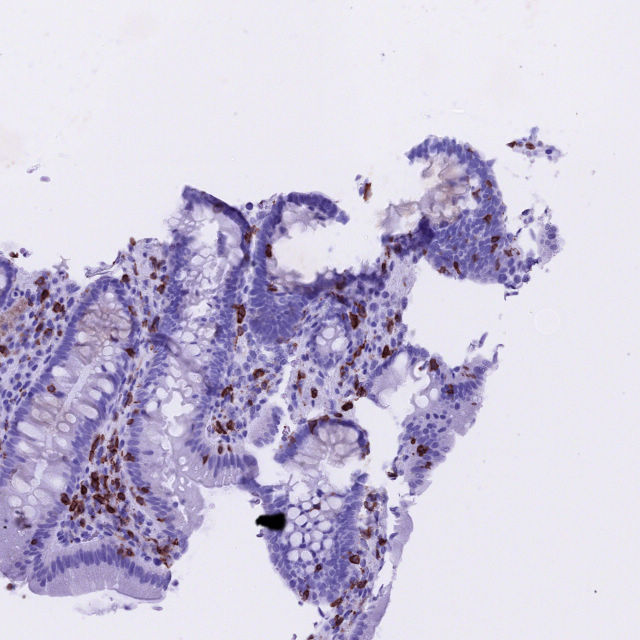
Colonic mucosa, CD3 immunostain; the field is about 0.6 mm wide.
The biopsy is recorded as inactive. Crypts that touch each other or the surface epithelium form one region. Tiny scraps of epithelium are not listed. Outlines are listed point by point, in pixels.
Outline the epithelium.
188,187 170,226 164,304 149,333 146,371 127,420 125,477 166,542 182,551 203,520 201,486 234,487 258,497 269,557 288,588 307,602 333,603 361,561 359,521 368,475 357,470 348,485 338,488 322,461 339,468 351,458 363,460 370,450 365,430 343,417 312,420 274,455 288,479 262,484 256,456 243,447 214,443 207,424 233,356 238,293 251,258 249,324 264,345 281,344 324,291 344,287 358,276 321,273 306,282 299,272 279,264 274,244 288,239 295,225 345,225 349,217 320,193 292,192 275,203 253,234 240,210
428,135 404,154 410,165 426,164 420,173 422,180 436,177 415,203 419,212 415,251 440,275 479,284 498,283 504,286 506,296 517,295 531,279 533,266 543,266 562,249 564,241 550,222 551,210 547,208 536,218 530,208 519,217 525,226 536,222 540,227 531,235 537,251 525,253 518,244 519,236 506,228 507,207 493,171 494,162 469,143
506,144 508,147 525,155 529,159 530,164 535,161 536,157 544,156 550,162 556,162 563,156 562,152 553,144 546,144 537,138 538,128 532,128 528,137 514,139
103,277 82,294 59,345 10,423 0,455 0,574 37,595 109,590 157,603 164,599 170,577 111,541 65,550 52,546 109,406 138,353 134,304 119,280
0,256 0,311 5,304 16,279 16,271 11,262
341,309 331,308 327,311 308,339 310,358 323,370 338,367 355,345 353,322
495,355 488,360 479,354 449,371 438,356 423,347 408,344 389,352 366,380 367,398 384,408 383,396 396,392 408,376 414,382 422,378 421,375 415,375 416,368 420,373 424,371 429,379 411,397 413,410 396,422 402,428 397,437 396,454 383,464 389,480 402,477 408,488 406,493 399,496 398,504 388,509 395,523 393,531 386,538 384,554 390,555 389,560 394,568 401,561 404,546 413,531 410,500 421,495 431,484 431,472 445,461 455,444 455,436 464,436 474,425 484,399 488,372 498,368 499,360
276,404 266,410 251,431 250,442 259,449 272,444 279,432 284,411
391,584 380,586 366,605 347,639 373,639 390,602
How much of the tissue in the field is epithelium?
About 65%.